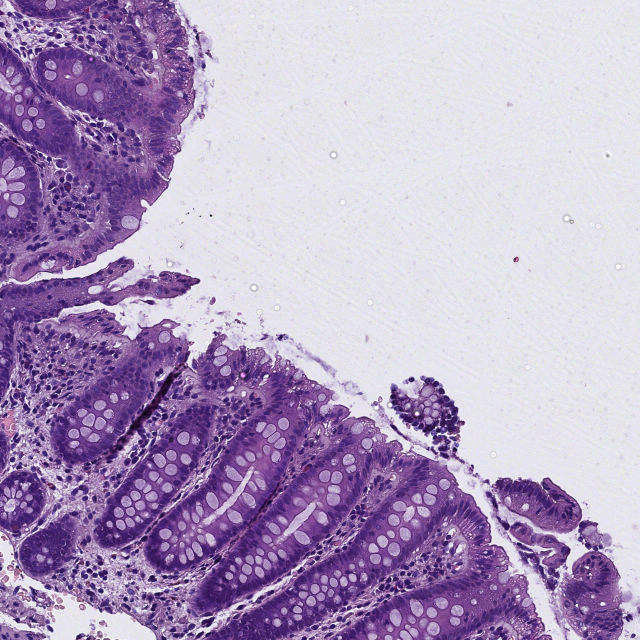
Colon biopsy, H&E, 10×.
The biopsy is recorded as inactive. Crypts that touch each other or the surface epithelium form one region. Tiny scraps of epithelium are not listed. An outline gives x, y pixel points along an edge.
Epithelium makes up about 60% of the tissue, in 10 regions, 6 cut by the border.
Epithelium:
(170, 0) (119, 0) (129, 5) (140, 36) (151, 47) (155, 80) (127, 78) (98, 58) (64, 47) (37, 59) (34, 80) (0, 40) (0, 121) (43, 152) (64, 158) (103, 197) (102, 214) (89, 233) (27, 257) (15, 272) (20, 280) (43, 273) (49, 278) (0, 291) (0, 404) (16, 364) (16, 335) (22, 325) (95, 302) (112, 307) (133, 298) (169, 300) (200, 281) (164, 270) (122, 286) (118, 280) (135, 265) (125, 257) (86, 277) (62, 277) (136, 233) (143, 215) (170, 185) (181, 125) (196, 96) (188, 35); excluding (51, 99) (96, 118) (133, 126) (141, 135) (146, 151) (142, 162) (114, 162) (94, 153) (79, 140) (73, 125)
(14, 1) (22, 12) (33, 18) (43, 21) (59, 21) (81, 14) (100, 0)
(0, 140) (0, 242) (15, 245) (40, 230) (43, 194) (32, 160) (18, 146)
(52, 423) (53, 450) (75, 466) (111, 448) (166, 369) (190, 366) (210, 396) (253, 391) (263, 398) (208, 479) (156, 525) (145, 546) (154, 569) (183, 573) (245, 533) (191, 599) (191, 609) (202, 615) (288, 573) (340, 524) (373, 475) (396, 480) (344, 550) (206, 639) (298, 634) (400, 569) (438, 530) (451, 532) (464, 547) (463, 568) (385, 602) (331, 639) (461, 639) (494, 623) (508, 624) (517, 639) (553, 639) (526, 578) (511, 571) (503, 548) (492, 542) (487, 517) (446, 467) (406, 451) (370, 419) (336, 403) (331, 390) (260, 349) (232, 348) (217, 331) (192, 359) (192, 343) (175, 335) (178, 324) (165, 318) (129, 338) (115, 366); excluding (325, 433) (329, 438) (328, 448) (316, 457) (294, 479) (282, 496) (264, 514) (263, 511) (274, 497) (303, 439) (314, 431)
(126, 330) (126, 326) (116, 319) (116, 315) (105, 308) (71, 313) (61, 319) (65, 326) (75, 326) (86, 333) (98, 333) (102, 337) (119, 338)
(391, 390) (390, 402) (408, 426) (427, 434) (455, 431) (459, 419) (458, 410) (452, 400) (447, 399) (441, 384) (434, 379) (425, 378) (412, 395) (397, 387)
(27, 471) (12, 473) (0, 485) (0, 527) (11, 532) (34, 522) (47, 500) (46, 489) (40, 480)
(210, 403) (190, 404) (108, 501) (95, 523) (99, 545) (112, 550) (135, 540) (173, 502) (210, 440) (216, 414)
(497, 480) (493, 489) (500, 504) (519, 518) (513, 523) (503, 520) (501, 526) (520, 542) (540, 547) (537, 554) (540, 565) (557, 570) (571, 552) (551, 532) (565, 534) (577, 530) (577, 540) (588, 551) (574, 563) (572, 577) (560, 600) (562, 612) (582, 639) (620, 639) (624, 623) (620, 576) (604, 553) (611, 543) (610, 536) (599, 532) (595, 521) (583, 519) (579, 503) (548, 478) (540, 483) (525, 479)
(71, 517) (62, 516) (23, 543) (20, 561) (29, 575) (49, 575) (72, 559) (77, 547) (78, 527)